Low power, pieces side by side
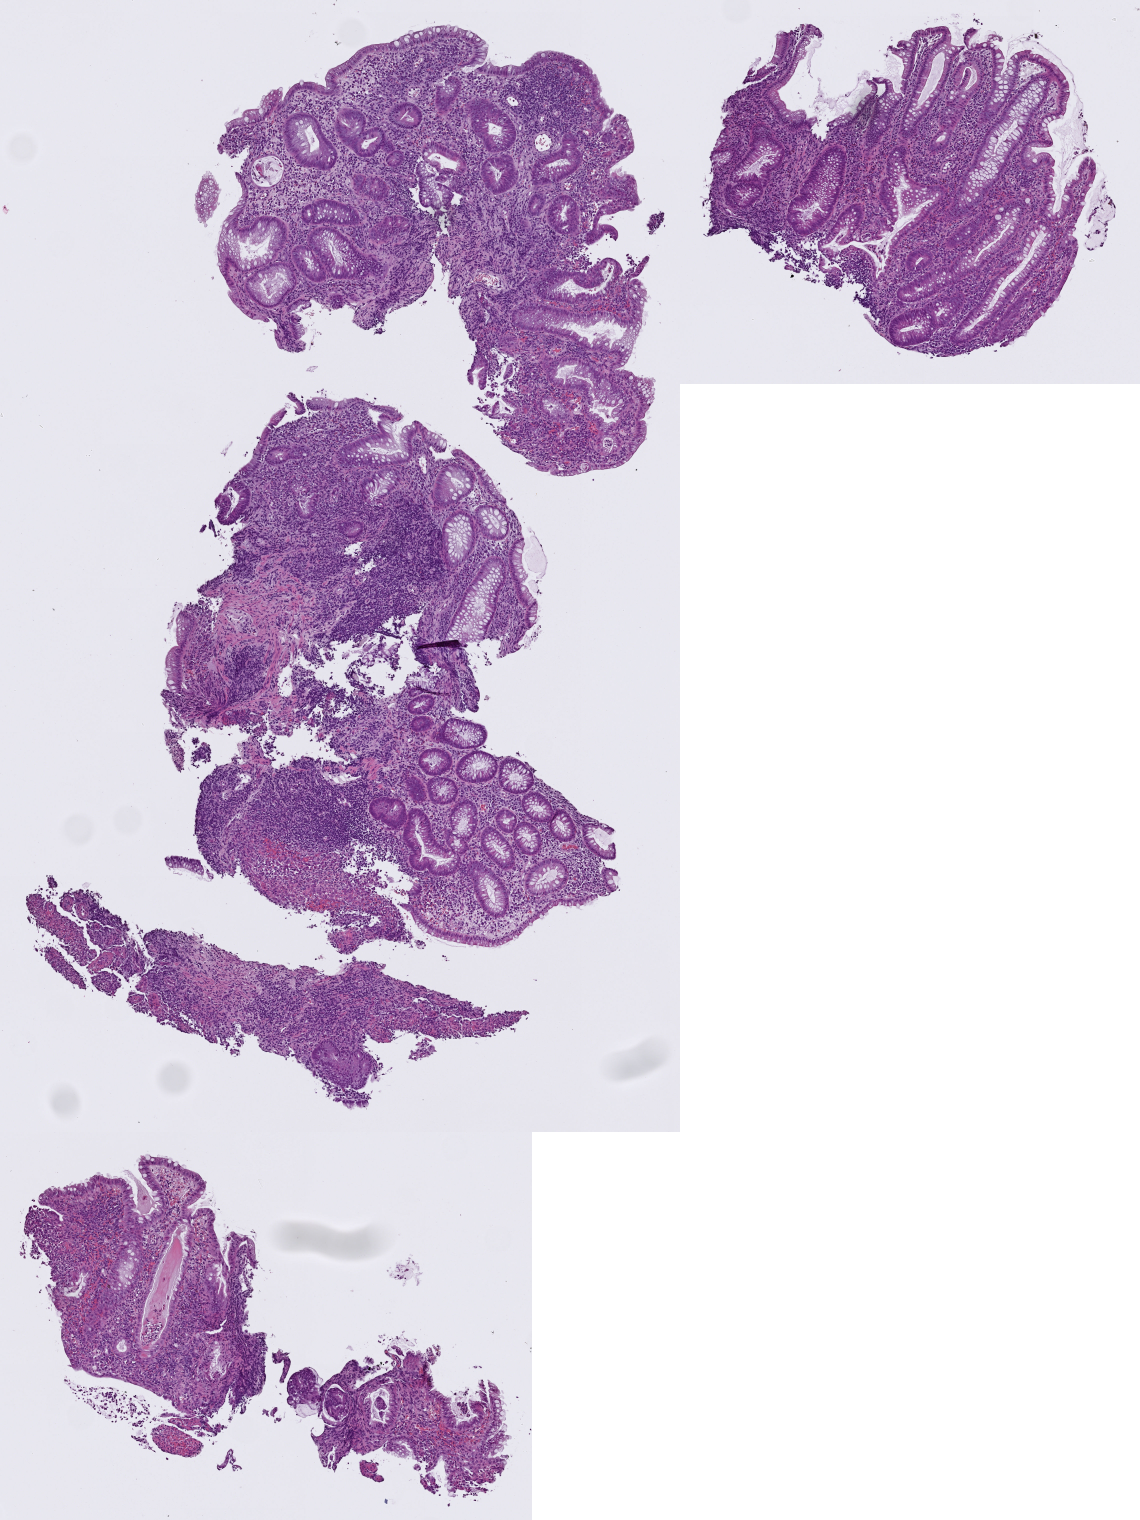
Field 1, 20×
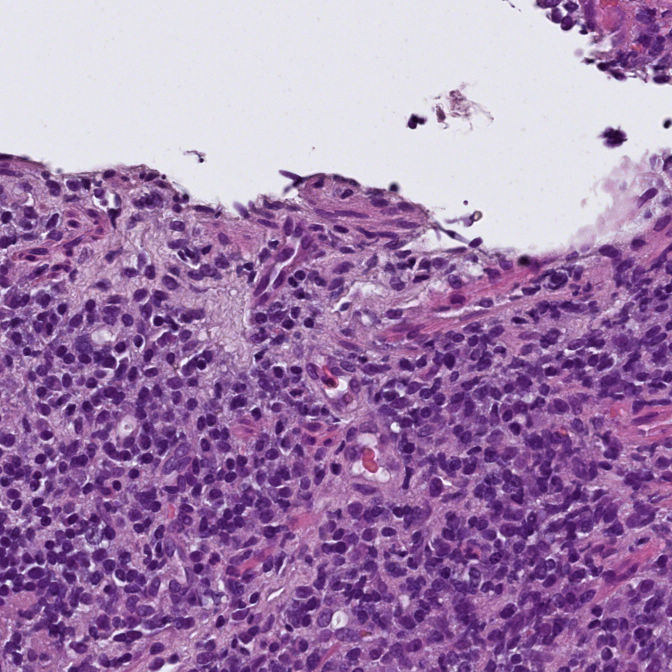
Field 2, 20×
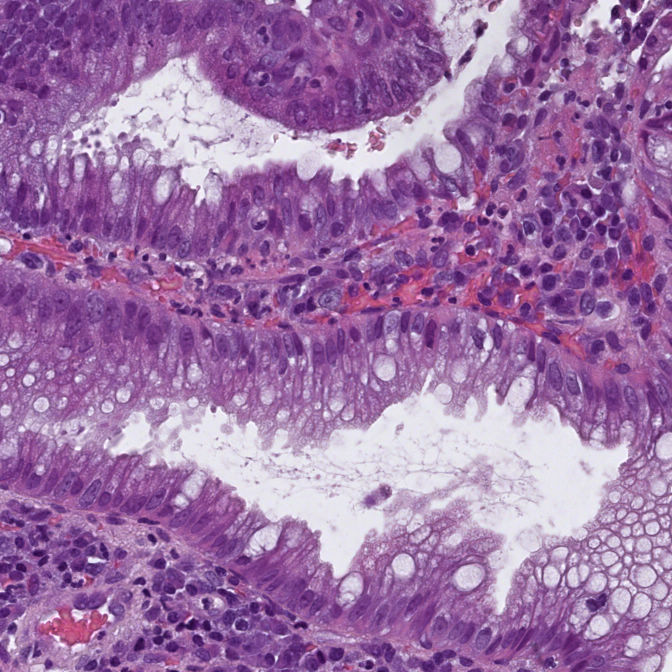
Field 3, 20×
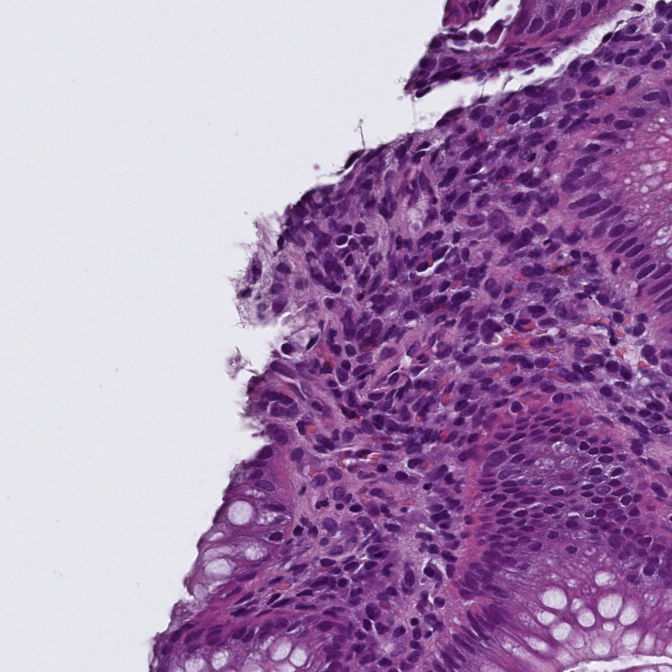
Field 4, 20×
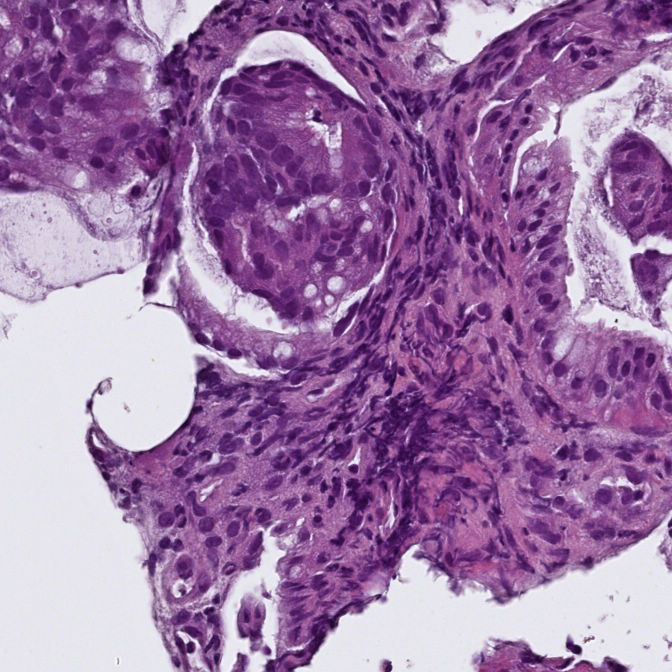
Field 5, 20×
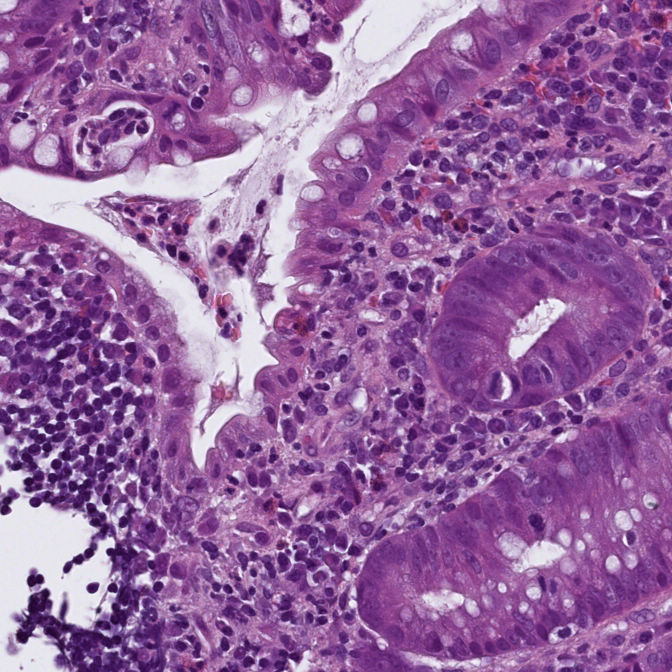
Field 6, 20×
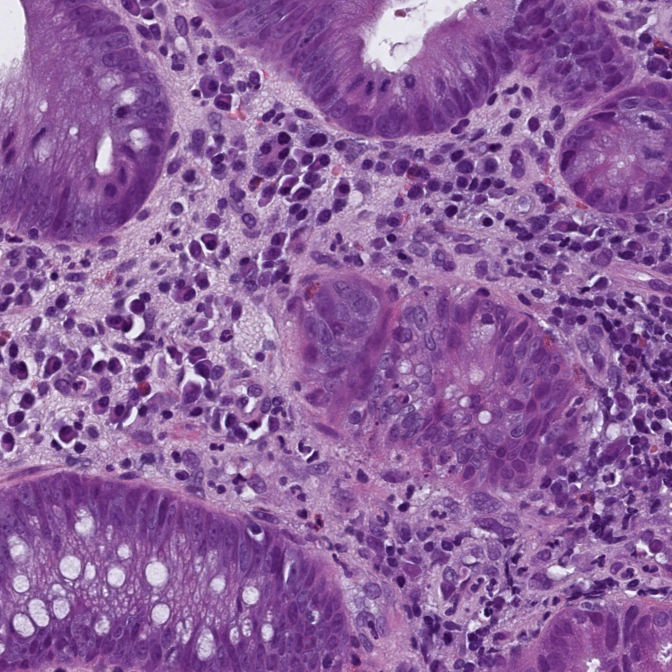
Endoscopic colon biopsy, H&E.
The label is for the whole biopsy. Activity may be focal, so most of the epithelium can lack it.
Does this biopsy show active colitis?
Active colitis: neutrophils are present within the epithelium.